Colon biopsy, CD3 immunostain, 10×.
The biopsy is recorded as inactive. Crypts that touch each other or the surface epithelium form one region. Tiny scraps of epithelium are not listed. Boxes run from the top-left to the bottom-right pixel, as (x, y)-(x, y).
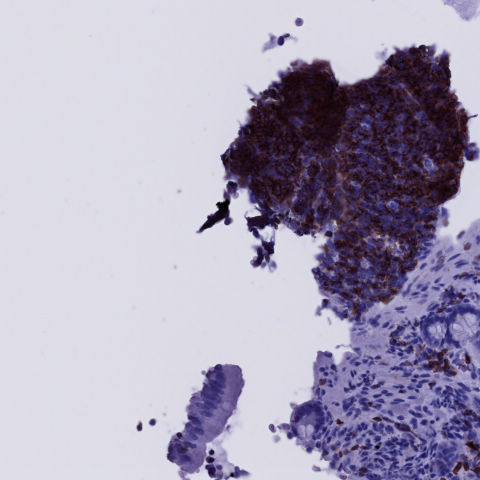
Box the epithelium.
(169, 365)-(244, 473)
(421, 305)-(479, 360)
(290, 401)-(327, 450)
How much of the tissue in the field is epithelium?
About 10%.